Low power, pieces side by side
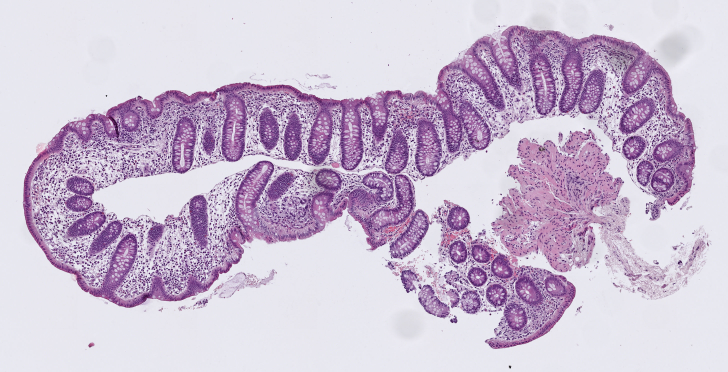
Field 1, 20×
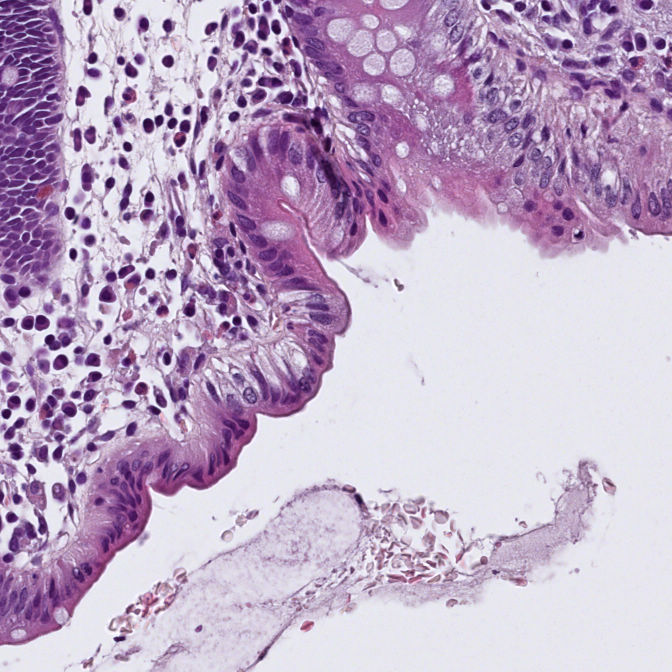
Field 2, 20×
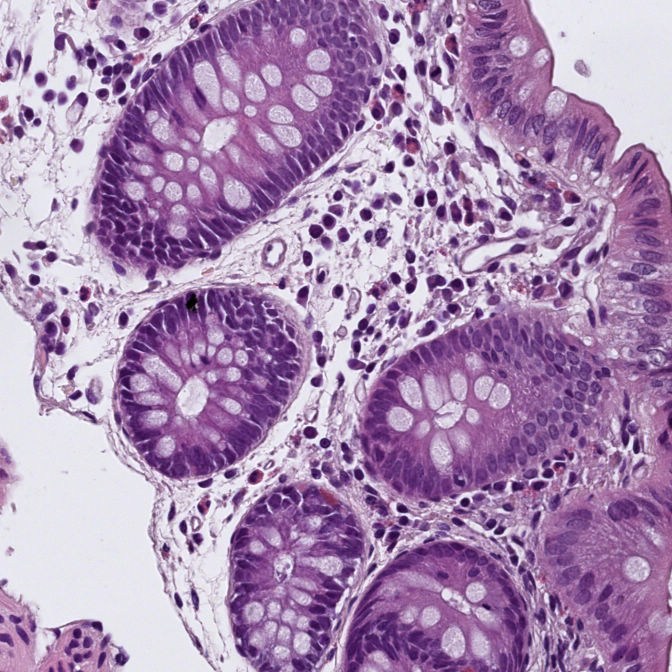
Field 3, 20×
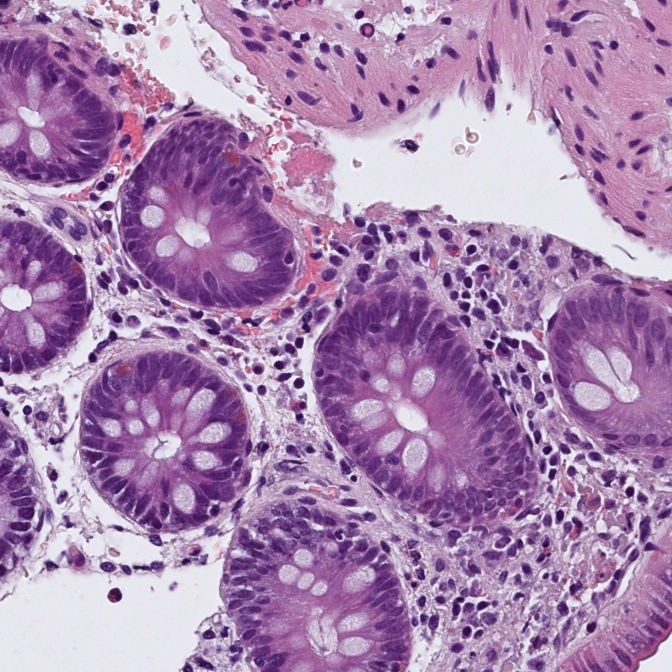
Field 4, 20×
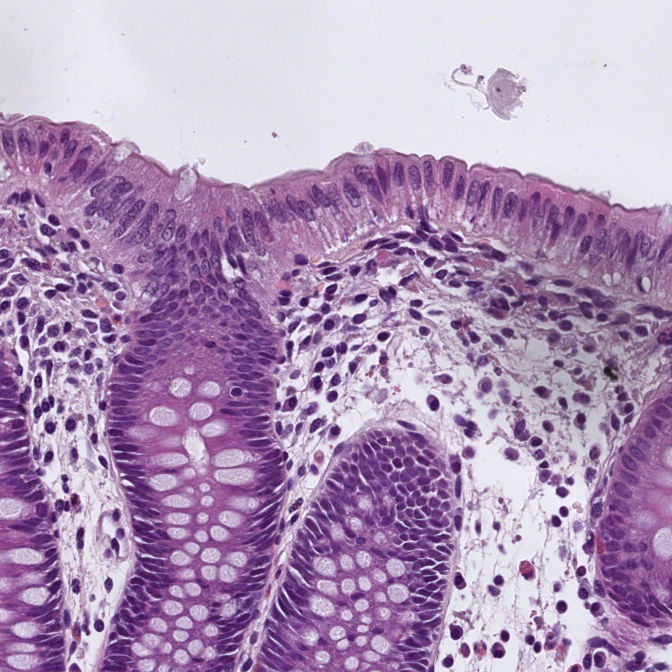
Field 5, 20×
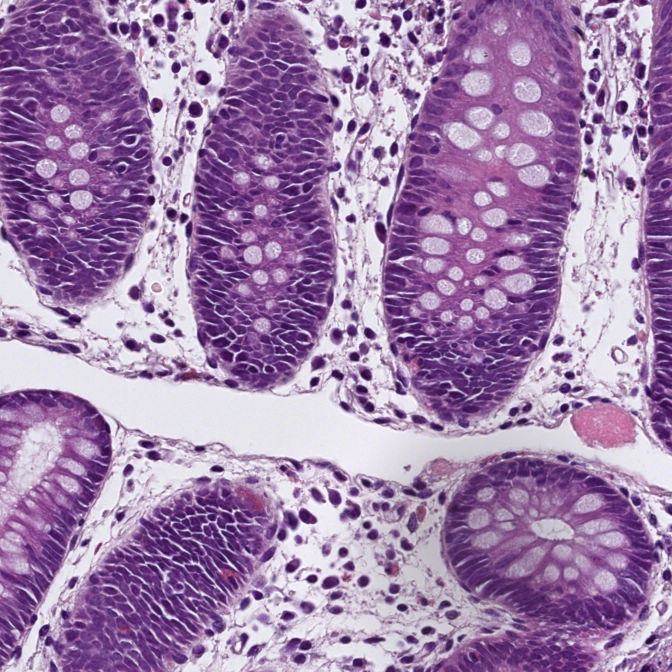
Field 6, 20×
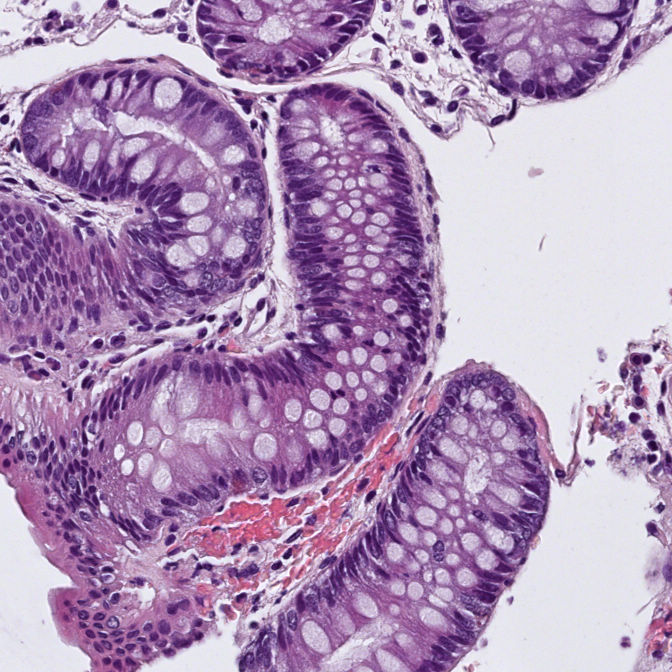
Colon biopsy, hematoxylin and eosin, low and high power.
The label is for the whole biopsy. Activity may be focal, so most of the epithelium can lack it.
No active colitis: no neutrophils within the epithelium.